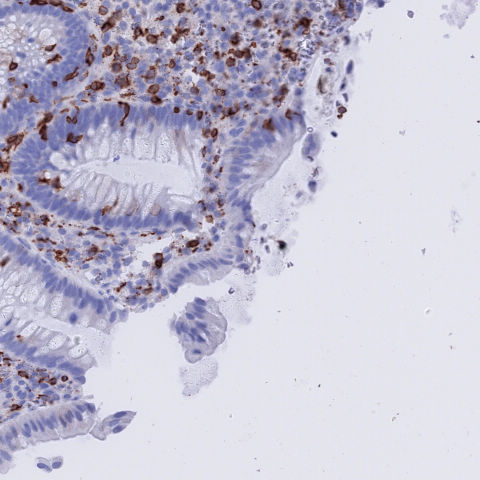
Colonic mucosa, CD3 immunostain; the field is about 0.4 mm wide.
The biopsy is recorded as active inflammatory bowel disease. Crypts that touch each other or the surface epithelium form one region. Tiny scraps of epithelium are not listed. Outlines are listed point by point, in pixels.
Epithelium:
64,3 0,4 0,143 76,92 94,61 90,25
322,139 308,124 305,95 300,90 290,106 253,120 230,142 219,197 186,202 178,200 168,187 157,191 151,183 121,181 93,171 90,165 133,159 140,145 150,149 155,159 160,148 168,145 180,164 187,155 197,154 207,160 217,139 211,122 202,113 178,105 103,102 69,108 45,120 19,145 9,167 26,198 43,211 79,225 131,233 193,233 205,223 225,218 228,228 219,248 181,262 168,274 158,290 160,299 166,300 185,284 208,286 234,269 246,277 254,274 253,246 260,221 253,199 280,170 297,143 301,143 301,155 307,161 320,153
0,228 0,348 83,386 86,373 98,363 88,349 72,352 80,344 79,334 95,330 109,336 130,312
226,296 218,299 197,296 172,321 171,329 183,347 183,356 187,361 195,363 209,357 223,341 223,336 229,329 222,305 228,302
135,414 129,409 120,410 101,418 100,407 84,399 26,414 0,431 0,475 12,468 15,452 40,443 90,435 99,441 105,441 109,435 122,432
Epithelium makes up about 50% of the tissue, in 5 regions, 3 cut by the border.